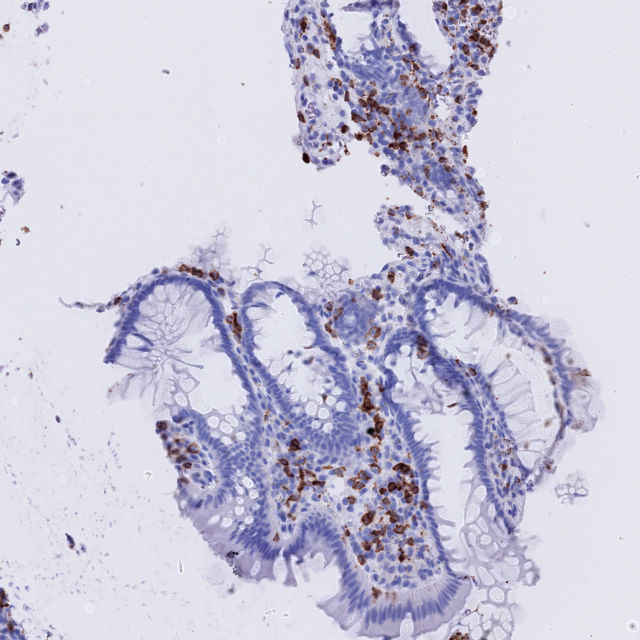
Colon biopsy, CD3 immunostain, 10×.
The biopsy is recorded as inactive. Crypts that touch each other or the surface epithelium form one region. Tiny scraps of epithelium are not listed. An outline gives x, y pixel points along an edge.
Epithelium:
373,20 369,25 368,34 362,36 355,47 343,52 339,64 356,79 375,85 393,85 397,80 397,74 387,49 382,44 380,24 377,20
344,8 345,12 370,13 374,11 388,11 393,14 398,14 399,0 365,0 355,2
399,22 397,25 398,36 406,46 408,52 417,60 421,68 427,72 431,72 434,69 434,64 432,62 427,62 424,59 422,45 417,40 417,37 403,22
425,160 422,164 421,171 428,181 444,189 450,188 454,184 455,180 453,174 446,166 435,159
139,288 104,361 128,370 126,388 138,381 142,397 152,388 155,411 189,425 209,450 216,485 202,490 180,478 172,497 238,578 275,582 282,565 283,584 296,587 296,572 320,559 322,570 333,566 340,576 337,592 319,608 345,632 399,639 409,628 417,639 467,612 478,616 478,639 511,639 517,606 508,600 511,563 522,576 534,570 517,523 525,506 517,503 510,514 497,492 485,414 470,379 524,478 537,482 554,475 555,452 567,431 592,431 599,417 592,373 550,322 492,302 456,280 434,278 418,289 411,308 417,326 402,327 384,347 380,396 419,477 420,505 442,575 421,589 384,593 367,580 332,515 313,511 287,541 281,537 268,485 265,416 211,286 164,273; excluding 556,419 558,426 552,443 546,446 531,462 527,463 522,453 524,451 528,452 531,444 534,442 531,438 533,431 531,426 540,421 542,427 547,429 554,424 554,420; excluding 445,407 448,409 455,408 458,415 462,413 470,416 470,420 467,423 468,439 464,449 471,453 471,458 464,464 464,467 471,470 472,476 464,481 465,484 470,486 470,493 463,510 466,514 468,513 472,504 479,508 477,516 473,520 468,521 460,531 459,542 461,545 452,548 447,548 444,545 445,542 452,539 452,536 450,534 443,535 439,531 439,527 444,525 454,528 456,524 452,520 445,519 440,515 439,510 444,507 442,505 435,505 430,500 431,494 439,491 437,486 430,487 428,484 430,480 438,481 440,479 434,473 439,467 437,465 430,465 431,462 438,460 437,451 433,448 436,443 433,441 426,442 425,439 428,436 426,434 419,439 416,438 416,434 422,430 419,418 422,413 445,416; excluding 193,326 200,329 210,323 213,326 211,336 202,344 214,353 223,353 229,359 231,373 238,378 245,391 246,401 240,405 242,410 239,413 234,408 228,413 216,409 202,413 192,407 190,392 185,384 194,381 195,377 189,371 192,364 184,359 192,351 182,347 180,340 189,334; excluding 432,328 445,319 447,311 459,309 462,304 467,308 468,315 464,325 469,327 473,334 487,327 490,319 495,319 496,337 493,342 495,346 503,344 521,352 524,347 534,355 538,354 542,362 550,369 549,380 558,389 553,395 554,415 541,422 538,418 527,421 521,428 515,428 514,422 522,414 535,413 536,410 531,395 531,381 521,375 518,367 511,360 512,354 507,352 492,370 486,371 487,357 482,355 478,361 475,360 476,356 473,353 478,351 477,346 471,346 464,353 468,360 465,362 450,353 446,348 440,348 438,339 447,338 449,335 435,332
256,282 243,294 239,310 250,363 284,416 318,451 347,451 357,422 356,391 345,359 304,292 279,281; excluding 255,310 269,316 271,304 282,296 287,296 303,318 306,331 312,337 310,343 301,349 289,349 283,354 300,358 301,363 313,373 313,381 320,383 323,389 317,394 320,402 314,398 295,400 292,397 295,393 292,388 280,382 280,375 270,371 271,365 258,358 255,351 261,347 256,338 263,333 261,327 256,327 260,318 253,314
347,291 334,302 333,324 344,339 361,342 372,329 375,309 360,294
Epithelium makes up about 50% of the tissue, in 7 regions, 2 cut by the border.